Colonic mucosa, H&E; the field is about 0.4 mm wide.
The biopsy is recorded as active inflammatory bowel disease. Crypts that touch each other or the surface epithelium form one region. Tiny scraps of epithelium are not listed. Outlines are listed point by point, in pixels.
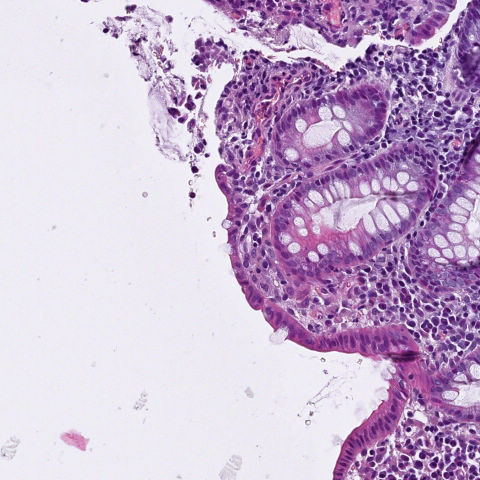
Epithelium:
386,92 379,85 363,84 292,107 272,135 277,163 306,171 357,151 384,126 389,105; excluding 327,108 330,111 331,119 337,121 340,128 328,142 309,145 305,141 305,135 312,126 322,120 320,109
457,0 435,0 432,12 409,34 409,41 417,45 433,37 436,31 448,21 450,13 456,7
473,0 460,26 456,63 462,76 479,88 479,0
216,168 215,181 227,203 223,226 231,246 231,264 250,307 262,313 275,333 284,332 287,340 320,353 334,351 358,354 378,362 388,360 392,367 387,397 346,438 341,446 332,479 345,479 351,463 361,452 394,432 413,388 454,420 479,427 479,401 467,404 455,402 461,386 479,387 479,348 433,374 424,366 416,342 402,327 360,326 341,331 313,332 267,299 248,278 239,257 239,240 247,204 239,190 229,182 229,167 220,165
434,153 403,143 302,183 272,220 272,243 284,270 304,288 367,261 403,236 436,187; excluding 376,202 375,208 369,213 375,228 373,233 366,228 364,220 361,218 353,228 343,230 340,227 342,211 346,207 365,202
479,134 465,152 452,187 408,250 411,270 430,292 446,294 479,278 479,235 467,229 479,198
Epithelium makes up about 35% of the tissue, in 6 regions, 4 cut by the border.